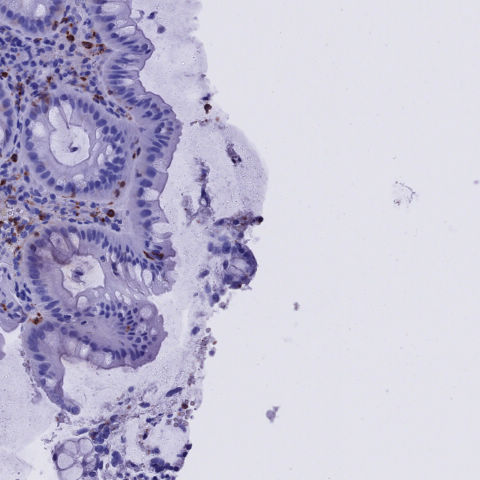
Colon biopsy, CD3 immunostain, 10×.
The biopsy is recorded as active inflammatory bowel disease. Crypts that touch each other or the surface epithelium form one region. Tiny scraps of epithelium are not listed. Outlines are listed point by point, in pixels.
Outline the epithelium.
(0, 81) (0, 157) (9, 149) (14, 133) (12, 102)
(0, 15) (23, 31) (40, 35) (59, 25) (66, 0) (0, 0)
(135, 0) (89, 0) (94, 19) (113, 50) (104, 70) (106, 87) (134, 116) (135, 123) (113, 119) (87, 98) (62, 92) (40, 99) (24, 124) (23, 149) (37, 177) (55, 192) (74, 198) (120, 197) (132, 177) (135, 151) (140, 150) (128, 203) (130, 234) (53, 225) (34, 239) (25, 253) (27, 275) (46, 312) (104, 331) (91, 333) (45, 321) (31, 328) (23, 340) (34, 380) (72, 415) (78, 415) (83, 404) (65, 389) (70, 367) (130, 371) (157, 358) (166, 331) (154, 298) (174, 286) (180, 266) (175, 229) (163, 198) (183, 126) (172, 107) (149, 91) (142, 79) (154, 46) (141, 26)
(210, 245) (207, 252) (213, 265) (210, 273) (217, 280) (234, 289) (240, 289) (256, 276) (257, 261) (249, 249) (231, 242)
(103, 436) (85, 434) (58, 443) (52, 453) (57, 477) (59, 479) (100, 479) (103, 458) (107, 450) (103, 443)
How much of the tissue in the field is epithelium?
About 45%.